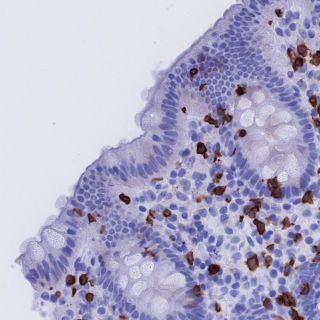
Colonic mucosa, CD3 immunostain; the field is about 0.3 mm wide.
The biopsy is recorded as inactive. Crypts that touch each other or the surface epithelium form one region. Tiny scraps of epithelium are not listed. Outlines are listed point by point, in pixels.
Epithelium makes up about 60% of the tissue, in 3 regions, 3 cut by the border.
Epithelium:
319,0 238,0 157,74 135,120 140,133 103,149 16,262 34,291 59,286 87,250 93,284 122,315 209,319 194,272 133,207 133,196 174,166 192,117 218,135 239,178 262,198 291,201 309,190 319,170 316,126 284,70 272,25 297,5 319,30
233,319 282,319 275,314 268,313 263,309 258,308 254,305 239,305 235,310 235,315
319,256 301,266 296,280 296,294 306,319 319,319